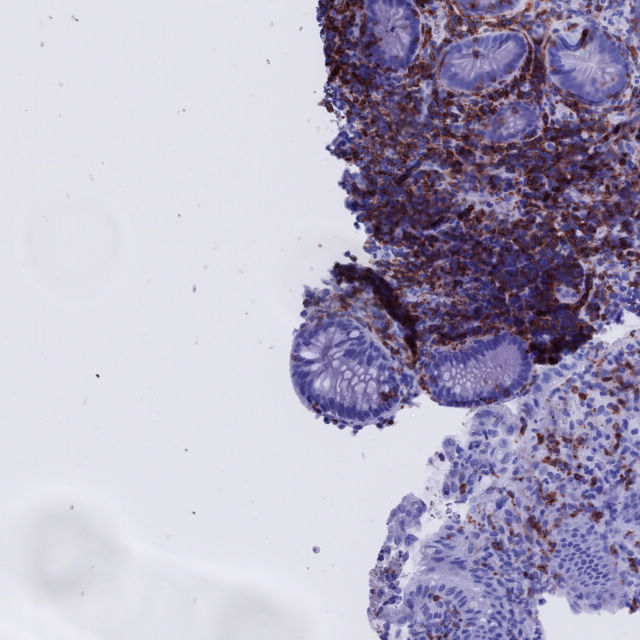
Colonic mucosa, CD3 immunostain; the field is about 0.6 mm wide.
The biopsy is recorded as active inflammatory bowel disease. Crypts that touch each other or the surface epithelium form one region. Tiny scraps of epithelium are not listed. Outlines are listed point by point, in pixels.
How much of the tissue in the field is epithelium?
About 25%.
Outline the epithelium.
(368, 0) (359, 28) (362, 55) (381, 68) (397, 71) (406, 67) (421, 40) (418, 12) (408, 0)
(527, 40) (510, 31) (457, 41) (442, 53) (437, 63) (439, 77) (461, 91) (489, 87) (519, 69) (528, 54)
(458, 0) (474, 11) (483, 14) (500, 14) (512, 10) (522, 0)
(536, 107) (526, 102) (508, 102) (493, 114) (489, 121) (488, 134) (495, 141) (509, 140) (522, 135) (538, 121)
(571, 25) (549, 44) (552, 75) (572, 97) (589, 105) (603, 105) (623, 96) (631, 81) (631, 65) (624, 49) (595, 24)
(301, 330) (291, 350) (290, 371) (309, 405) (355, 421) (373, 420) (395, 408) (401, 397) (397, 371) (361, 327) (331, 318)
(609, 341) (594, 337) (568, 359) (535, 370) (525, 339) (513, 332) (497, 333) (430, 355) (418, 385) (443, 407) (474, 410) (469, 435) (505, 447) (526, 435) (551, 391) (606, 352)
(424, 497) (409, 492) (389, 512) (385, 521) (387, 542) (400, 547) (410, 547) (417, 542) (422, 519) (429, 509)
(638, 489) (625, 495) (619, 502) (619, 519) (626, 533) (626, 537) (634, 543) (639, 551)
(450, 516) (421, 543) (415, 555) (415, 570) (403, 589) (400, 604) (380, 604) (375, 608) (375, 615) (403, 625) (417, 617) (422, 604) (443, 600) (451, 604) (463, 620) (462, 639) (503, 639) (505, 603) (502, 591) (466, 555) (466, 528) (459, 519)
(568, 514) (547, 538) (554, 577) (573, 614) (611, 612) (625, 595) (626, 587) (612, 554) (593, 522)